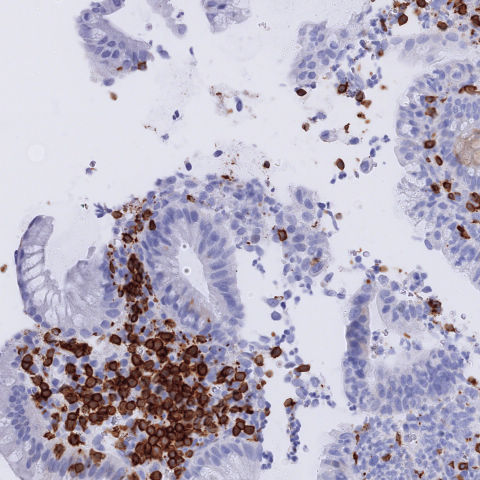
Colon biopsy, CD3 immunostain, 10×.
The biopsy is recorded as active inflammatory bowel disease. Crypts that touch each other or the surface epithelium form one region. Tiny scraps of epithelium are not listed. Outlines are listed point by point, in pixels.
Epithelium makes up about 40% of the tissue, in 12 regions, 9 cut by the border.
Epithelium:
77,19 77,33 96,72 105,81 115,82 137,71 147,71 148,62 155,59 152,46 126,33 108,17 124,7 126,0 96,2
145,0 150,10 164,20 165,26 177,38 181,39 186,35 188,26 182,21 170,0
201,0 204,15 214,34 225,31 233,23 243,23 251,15 250,9 242,5 242,0
371,0 363,0 360,10 354,11 343,26 329,26 323,20 307,22 297,32 300,49 294,65 295,79 299,83 316,81 322,70 350,58 356,42 369,36 366,20 373,12
399,38 395,43 401,48 403,59 432,69 413,81 406,101 397,108 394,152 405,170 396,186 398,193 405,196 399,203 414,227 422,230 419,239 426,249 439,250 451,267 463,273 479,291 479,246 450,212 423,146 426,107 433,97 479,70 479,55 448,59 448,55 466,52 470,47 469,41 454,31 429,31
457,97 443,109 439,146 455,174 479,190 479,96
37,215 14,255 23,312 35,327 17,331 4,341 0,352 0,455 18,479 138,479 99,449 71,450 55,441 33,406 19,360 33,349 40,333 78,342 100,339 116,326 124,306 109,248 103,244 92,257 75,264 59,286 47,268 54,222 49,216
172,206 135,247 151,292 185,331 234,347 246,319 237,250 221,218 195,206; excluding 182,244 188,244 190,252 200,261 199,272 202,274 202,280 207,284 209,291 207,297 193,286 181,271 181,264 177,257
298,189 292,194 290,209 302,220 309,231 319,228 322,215 313,199 313,194 305,189
368,270 350,299 346,314 346,350 341,373 348,407 355,413 394,416 448,396 465,380 468,367 465,354 448,345 434,347 411,363 400,360 391,366 375,363 374,333 370,328 374,305 387,330 407,340 425,332 435,336 441,326 443,304 435,297 400,299 394,290 380,285 375,272
274,455 251,441 217,443 196,457 181,479 260,479 271,470
350,429 334,429 331,432 332,441 322,451 316,479 352,479 351,461 356,436